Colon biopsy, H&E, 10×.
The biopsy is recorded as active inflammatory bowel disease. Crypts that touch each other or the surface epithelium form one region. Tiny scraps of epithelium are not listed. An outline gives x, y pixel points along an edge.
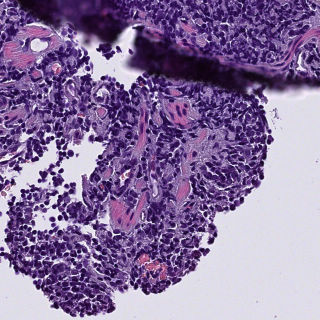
There is no epithelium in this field.